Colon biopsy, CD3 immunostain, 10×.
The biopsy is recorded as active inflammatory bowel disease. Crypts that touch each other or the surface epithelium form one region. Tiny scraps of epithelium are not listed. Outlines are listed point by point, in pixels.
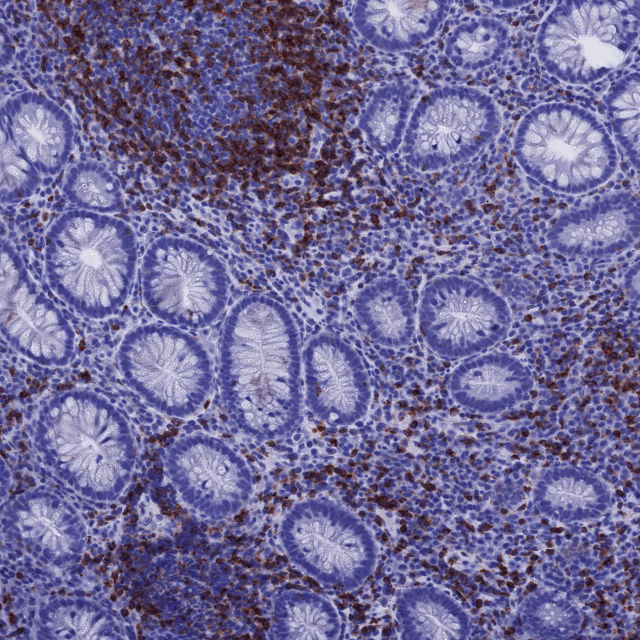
Epithelium makes up about 35% of the tissue, in 26 regions, 13 cut by the border.
Epithelium:
(36, 92) (0, 104) (0, 203) (16, 203) (37, 191) (42, 178) (59, 171) (74, 147) (68, 114); excluding (38, 109) (43, 111) (44, 115) (42, 120) (48, 125) (45, 133) (50, 136) (46, 141) (46, 144) (41, 146) (27, 132) (26, 128) (20, 122) (21, 119) (24, 119) (29, 124) (37, 123) (38, 118) (36, 112)
(0, 23) (0, 68) (11, 61) (15, 48) (9, 31)
(354, 23) (372, 44) (385, 51) (405, 51) (435, 33) (448, 10) (448, 0) (394, 0) (405, 14) (399, 22) (387, 9) (374, 6) (387, 0) (357, 0)
(359, 123) (381, 152) (396, 149) (405, 133) (406, 160) (424, 170) (466, 161) (499, 131) (491, 99) (467, 87) (445, 87) (416, 101) (408, 87) (389, 85) (375, 93)
(500, 23) (484, 19) (459, 27) (447, 42) (451, 59) (464, 69) (479, 69) (494, 63) (509, 44) (509, 33)
(531, 112) (519, 126) (514, 154) (530, 176) (553, 190) (583, 193) (613, 174) (617, 153) (606, 129) (591, 113) (565, 103) (546, 104); excluding (585, 147) (578, 157) (569, 163) (559, 159) (549, 159) (544, 156) (547, 146) (546, 140) (551, 135) (563, 138) (569, 134) (571, 138) (578, 138) (580, 144)
(639, 0) (568, 0) (558, 6) (540, 27) (537, 36) (537, 52) (545, 68) (563, 80) (578, 84) (593, 82) (609, 71) (605, 67) (585, 66) (580, 45) (569, 46) (561, 52) (558, 46) (570, 34) (577, 37) (589, 31) (601, 41) (624, 53) (629, 52) (639, 35)
(632, 72) (612, 87) (604, 103) (619, 142) (630, 162) (639, 170) (639, 115) (620, 116) (623, 111) (639, 107) (639, 72)
(0, 238) (0, 332) (37, 363) (64, 365) (74, 350) (71, 326) (37, 289) (17, 252)
(82, 162) (69, 171) (64, 186) (78, 209) (66, 213) (46, 237) (46, 270) (72, 307) (90, 317) (106, 317) (128, 297) (138, 244) (127, 225) (106, 215) (126, 209) (116, 177) (104, 165); excluding (95, 246) (102, 256) (103, 264) (99, 269) (96, 270) (90, 267) (87, 270) (83, 284) (84, 288) (81, 294) (77, 290) (77, 287) (83, 271) (82, 263) (79, 256) (72, 253) (69, 249) (74, 248) (79, 250) (83, 247)
(164, 238) (149, 249) (144, 260) (146, 303) (169, 322) (203, 327) (221, 316) (226, 305) (225, 267) (193, 241); excluding (180, 271) (182, 271) (188, 277) (191, 278) (194, 283) (201, 283) (205, 289) (203, 293) (196, 292) (190, 296) (189, 298) (192, 304) (190, 308) (185, 308) (182, 305) (183, 300) (182, 285) (184, 282) (184, 278) (180, 275) (179, 273)
(639, 197) (619, 193) (563, 214) (551, 225) (551, 245) (577, 258) (602, 259) (621, 253) (639, 236)
(128, 334) (118, 359) (129, 386) (169, 416) (196, 413) (212, 389) (213, 368) (204, 348) (169, 327) (142, 325)
(237, 305) (220, 340) (222, 398) (231, 422) (260, 439) (291, 432) (302, 422) (302, 368) (307, 401) (320, 421) (359, 422) (367, 412) (371, 388) (350, 346) (321, 335) (308, 345) (302, 363) (298, 331) (284, 306) (260, 295)
(510, 324) (510, 312) (499, 295) (459, 276) (434, 281) (422, 293) (416, 315) (407, 288) (396, 280) (369, 286) (354, 301) (355, 315) (374, 341) (400, 347) (418, 324) (429, 345) (446, 357) (461, 358) (488, 348)
(533, 379) (517, 360) (494, 354) (461, 365) (448, 382) (458, 403) (475, 411) (497, 413) (522, 401)
(639, 262) (631, 266) (625, 274) (625, 290) (630, 298) (639, 302)
(7, 508) (1, 520) (2, 528) (18, 546) (54, 566) (79, 558) (85, 545) (86, 527) (67, 501) (35, 490)
(61, 393) (40, 413) (38, 448) (45, 461) (78, 492) (100, 501) (111, 500) (131, 478) (137, 457) (125, 418) (89, 391)
(180, 441) (170, 451) (167, 468) (189, 505) (222, 518) (250, 501) (252, 473) (235, 452) (205, 435)
(298, 504) (285, 518) (280, 532) (291, 559) (326, 584) (342, 589) (361, 584) (376, 560) (376, 546) (367, 529) (354, 515) (332, 502) (309, 500)
(535, 486) (534, 498) (540, 510) (564, 523) (598, 519) (610, 507) (606, 485) (583, 470) (555, 467) (545, 472)
(36, 639) (125, 639) (101, 606) (83, 598) (51, 601) (39, 612)
(276, 600) (271, 616) (276, 639) (335, 639) (339, 634) (340, 622) (334, 608) (316, 593) (287, 592)
(397, 601) (404, 639) (466, 639) (471, 634) (470, 619) (463, 608) (439, 590) (409, 589)
(523, 601) (519, 619) (524, 631) (536, 639) (573, 639) (583, 628) (581, 610) (557, 589) (541, 589)